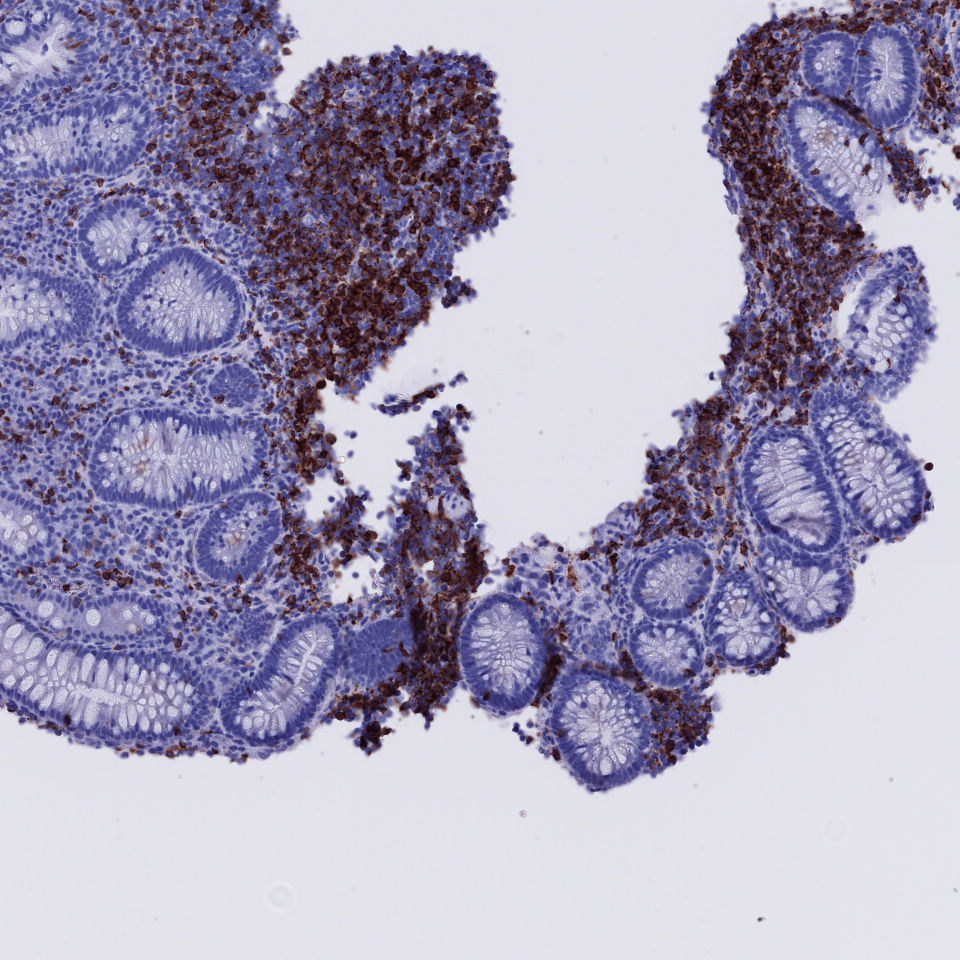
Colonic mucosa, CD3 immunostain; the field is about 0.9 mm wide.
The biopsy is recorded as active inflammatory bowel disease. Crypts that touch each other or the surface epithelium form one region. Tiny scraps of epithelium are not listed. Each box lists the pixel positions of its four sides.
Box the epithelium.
left=0, top=93, right=154, bottom=180
left=0, top=1, right=93, bottom=104
left=785, top=98, right=895, bottom=223
left=803, top=27, right=918, bottom=128
left=78, top=197, right=166, bottom=274
left=117, top=247, right=245, bottom=357
left=0, top=265, right=98, bottom=353
left=210, top=364, right=260, bottom=408
left=847, top=257, right=935, bottom=401
left=0, top=487, right=56, bottom=560
left=89, top=408, right=270, bottom=511
left=196, top=492, right=282, bottom=583
left=743, top=430, right=854, bottom=632
left=809, top=384, right=925, bottom=539
left=0, top=567, right=342, bottom=746
left=233, top=608, right=274, bottom=647
left=349, top=619, right=415, bottom=684
left=460, top=593, right=551, bottom=715
left=628, top=543, right=713, bottom=687
left=706, top=568, right=781, bottom=668
left=550, top=666, right=652, bottom=788
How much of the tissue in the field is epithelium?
About 35%.